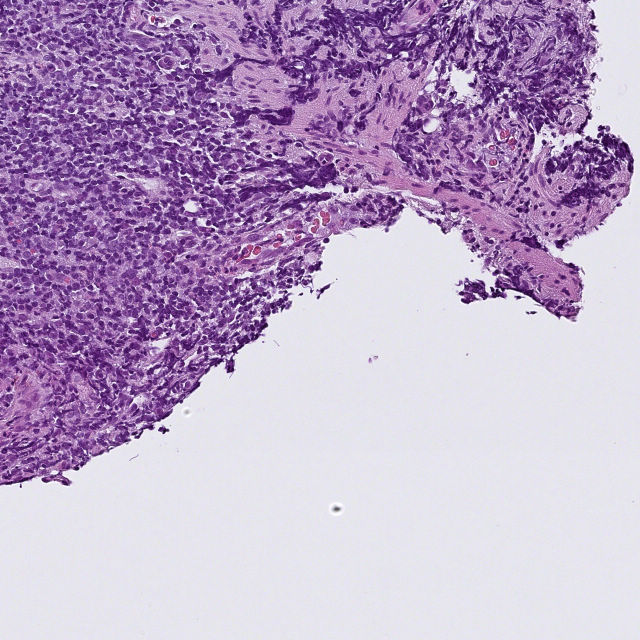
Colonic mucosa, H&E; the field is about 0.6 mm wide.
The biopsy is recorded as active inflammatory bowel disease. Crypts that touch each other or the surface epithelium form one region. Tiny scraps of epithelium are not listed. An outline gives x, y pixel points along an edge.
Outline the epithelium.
There is no epithelium in this field.